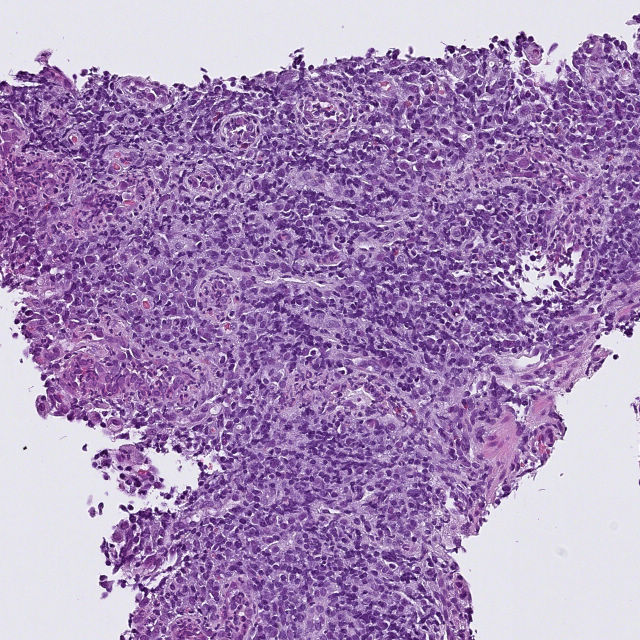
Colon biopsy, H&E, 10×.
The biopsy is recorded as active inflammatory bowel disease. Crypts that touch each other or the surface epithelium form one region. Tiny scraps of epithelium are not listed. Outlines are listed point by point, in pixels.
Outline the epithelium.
There is no epithelium in this field.